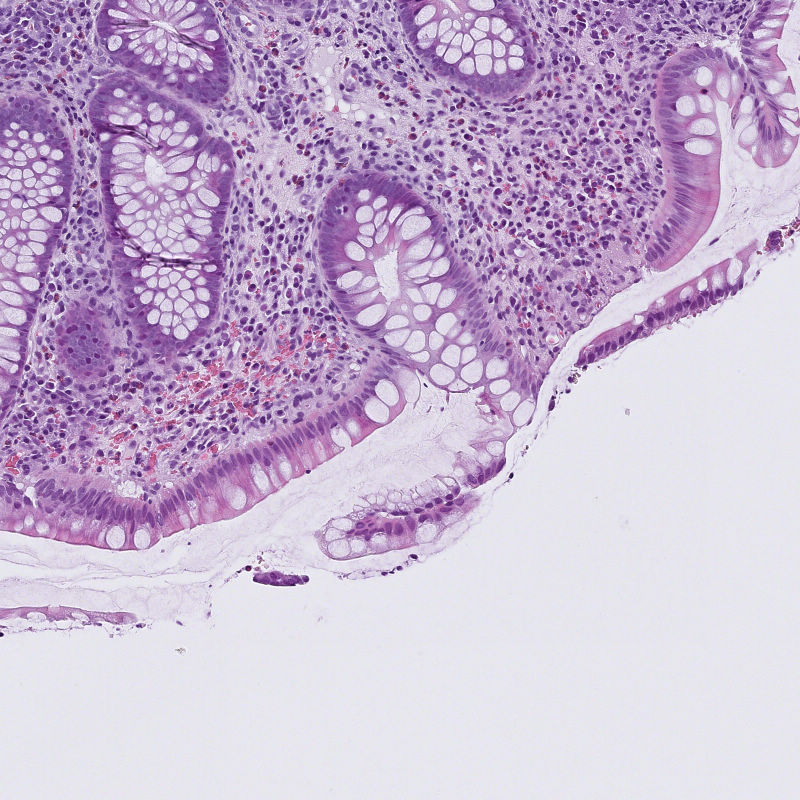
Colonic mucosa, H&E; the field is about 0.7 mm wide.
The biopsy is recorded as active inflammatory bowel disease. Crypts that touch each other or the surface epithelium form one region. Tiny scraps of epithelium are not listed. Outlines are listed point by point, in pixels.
Epithelium:
29,95 0,100 0,431 27,363 75,178 67,134 44,101
105,0 97,36 123,68 89,106 107,241 139,340 170,361 219,313 237,164 191,108 134,74 208,107 225,98 234,68 207,0; excluding 148,155 152,156 163,166 165,173 171,177 169,181 158,184 153,184 148,181 148,176 145,171 146,157
256,0 285,10 296,9 305,15 310,14 312,10 311,0
397,0 408,41 441,78 493,100 521,93 532,80 536,53 509,0
791,0 760,0 741,38 743,64 721,47 697,46 663,69 655,121 667,196 642,245 648,270 679,263 714,220 721,196 718,102 727,106 733,128 742,120 754,128 753,139 738,144 757,165 779,167 792,157 799,139 783,124 790,109 782,98 795,90 778,53
548,374 504,333 440,214 397,179 358,172 330,190 318,225 320,265 332,294 374,346 371,363 342,398 227,451 152,497 125,497 100,477 29,463 7,469 0,477 0,531 138,551 140,532 152,547 180,531 237,517 340,453 334,434 343,431 356,445 391,423 406,404 402,376 430,381 455,346 459,372 472,363 482,367 469,385 482,389 476,417 486,424 468,441 474,453 455,451 450,473 408,490 364,494 358,509 312,533 336,561 435,544 480,505 476,489 505,467 506,444 532,422; excluding 396,251 396,274 399,284 399,295 396,298 388,300 380,291 375,262 391,251
753,250 742,250 732,258 708,267 700,275 664,294 660,300 655,299 630,320 602,332 580,351 577,364 583,366 603,360 632,342 649,337 661,327 708,309 735,294 744,286
72,307 56,328 56,356 78,379 91,381 104,377 113,364 105,322 95,310 86,306
0,620 20,618 27,621 31,618 33,614 41,614 46,618 47,621 52,623 56,621 72,619 77,610 74,607 61,606 57,611 52,611 47,606 22,606 16,608 0,607
84,614 87,618 86,624 89,626 90,625 99,626 102,621 116,626 123,623 125,621 127,615 125,612 122,611 117,612 86,611
253,577 253,580 257,583 275,587 294,587 296,585 304,584 309,580 306,576 301,577 274,570 264,573 256,573
Epithelium makes up about 45% of the tissue, in 11 regions, 7 cut by the border.